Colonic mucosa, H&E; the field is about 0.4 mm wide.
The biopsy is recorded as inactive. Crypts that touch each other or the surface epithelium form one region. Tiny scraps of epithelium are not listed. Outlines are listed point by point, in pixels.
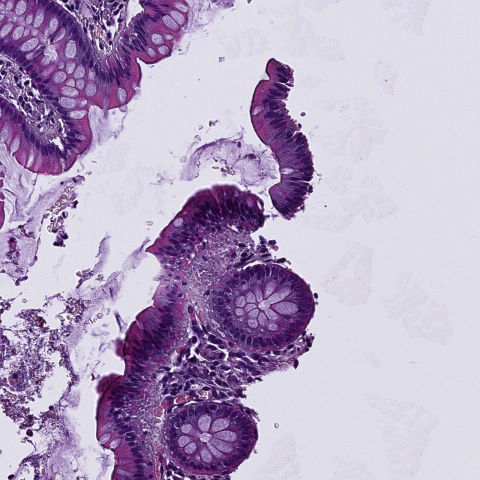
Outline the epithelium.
6,151 36,174 55,176 70,170 93,142 92,110 127,105 141,81 142,65 156,64 178,47 191,18 189,2 139,0 141,11 113,50 103,54 53,0 0,0 0,53 29,76 63,122 55,133 43,134 0,96 0,141
275,58 267,65 266,77 254,92 250,117 258,137 272,151 278,164 279,180 268,191 271,216 285,218 293,215 306,199 312,186 314,161 307,139 287,108 294,73
247,190 217,185 198,192 151,247 160,265 152,304 127,332 124,371 97,388 96,437 113,454 111,479 157,479 145,420 159,372 187,333 185,280 209,242 264,224 265,202
285,267 259,264 231,271 212,286 212,316 240,348 249,352 283,348 308,325 315,309 310,289
166,422 164,439 170,455 186,471 200,475 234,470 249,457 258,434 251,418 228,403 187,406
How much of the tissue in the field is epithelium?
About 50%.